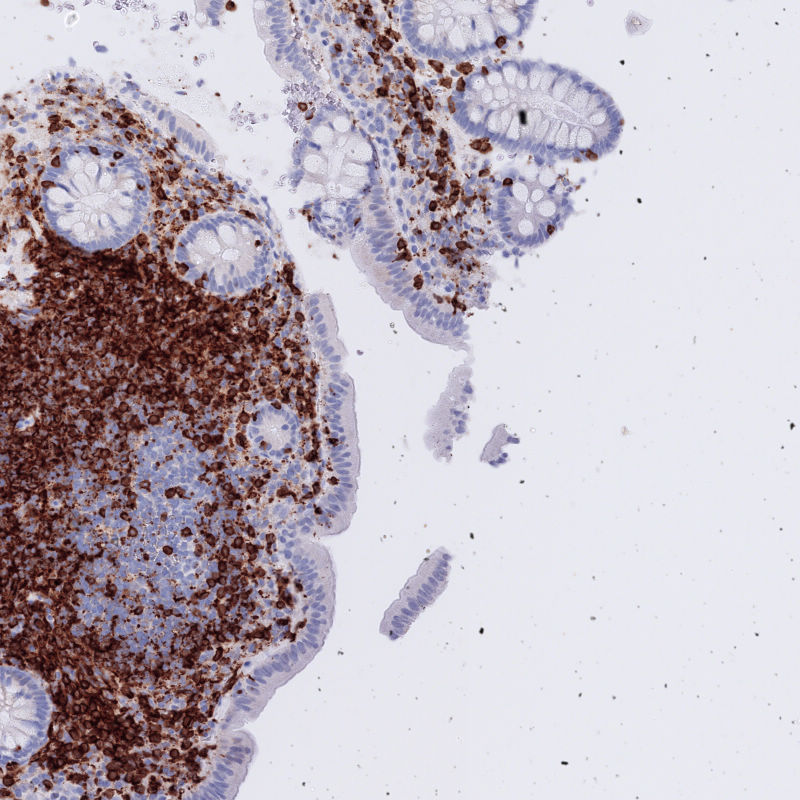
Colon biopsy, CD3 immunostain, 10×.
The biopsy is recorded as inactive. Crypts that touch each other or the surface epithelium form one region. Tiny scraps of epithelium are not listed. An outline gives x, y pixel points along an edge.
Epithelium makes up about 30% of the tissue, in 14 regions, 5 cut by the border.
Epithelium:
125,75 120,94 127,97 133,106 153,121 179,147 202,163 217,153 214,141 199,122 181,111 171,109 169,103 160,101 156,96 144,91 130,73
193,0 195,12 203,17 199,24 201,28 210,26 221,29 223,15 226,12 234,12 236,8 234,0
253,0 263,3 261,8 253,6 257,33 264,42 266,60 280,77 314,89 318,75 294,24 292,0
323,103 301,129 280,185 287,179 292,193 303,182 319,185 323,193 301,208 310,229 339,249 348,249 375,293 401,311 423,340 471,352 465,315 427,290 413,271 374,136 341,102
401,30 407,41 423,57 443,63 461,63 496,49 505,49 522,37 530,27 539,0 484,0 491,38 468,40 463,46 454,45 447,31 436,32 431,37 425,37 420,32 426,24 425,13 422,11 423,0 405,0 401,9
495,59 457,81 446,110 466,136 526,156 535,167 531,177 513,167 495,183 491,219 506,243 536,249 576,213 571,181 560,175 546,183 542,175 558,162 612,153 623,115 608,91 575,69 541,58
65,146 49,160 37,189 50,230 73,250 115,252 149,214 149,178 137,158 117,145; excluding 73,158 78,158 85,164 93,162 97,167 93,178 94,184 97,185 101,178 108,174 112,179 113,187 130,202 128,204 121,203 118,206 127,215 124,222 119,222 108,209 97,210 95,213 97,220 94,223 89,220 86,222 86,227 93,232 87,239 81,238 73,228 65,227 60,223 61,219 74,213 76,203 81,198 81,190 76,183 75,174 70,165
242,213 203,218 176,241 175,265 191,285 229,298 264,282 274,265 272,243 263,226
328,292 314,291 303,300 312,343 322,365 319,427 327,455 327,488 305,513 287,521 278,536 293,584 302,597 302,618 287,645 261,661 237,685 219,722 206,771 187,793 174,799 237,797 258,753 255,737 244,725 256,720 276,691 315,658 334,623 335,563 321,539 340,535 351,524 357,510 361,449 354,379 343,371 348,351 338,335 335,307
467,362 454,368 431,416 431,438 438,454 443,456 451,453 453,441 466,433 470,419 468,408 475,397 475,388 470,380 472,369
272,402 260,406 250,416 248,434 263,455 279,457 293,449 298,442 302,425 298,417 283,404
502,425 494,430 492,438 484,448 481,459 485,460 491,466 497,466 506,461 507,454 501,450 503,445 509,443 516,444 519,442 519,439 516,436 507,434
449,552 443,549 430,555 409,580 400,598 385,613 380,625 383,635 389,639 401,638 445,590 453,559
0,666 0,767 41,746 50,715 48,693 38,678